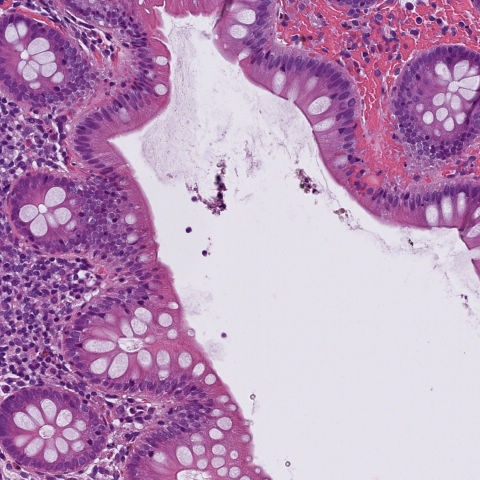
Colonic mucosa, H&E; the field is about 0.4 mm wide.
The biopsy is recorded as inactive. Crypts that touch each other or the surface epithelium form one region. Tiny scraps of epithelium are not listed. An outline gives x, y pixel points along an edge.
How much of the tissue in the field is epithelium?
About 65%.
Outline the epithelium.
(3, 16) (2, 91) (34, 109) (86, 101) (70, 134) (74, 168) (68, 176) (41, 170) (22, 177) (9, 196) (9, 217) (34, 247) (88, 256) (97, 269) (97, 294) (63, 332) (72, 368) (101, 391) (166, 405) (133, 448) (125, 479) (272, 479) (254, 462) (240, 406) (190, 333) (159, 258) (149, 204) (114, 142) (170, 100) (163, 13) (213, 15) (221, 53) (251, 83) (301, 111) (326, 170) (353, 200) (389, 226) (455, 229) (477, 254) (479, 280) (479, 181) (429, 179) (479, 141) (476, 50) (432, 44) (414, 57) (384, 105) (376, 152) (364, 136) (354, 81) (331, 58) (277, 40) (277, 0) (58, 0) (117, 40) (122, 58) (112, 67) (31, 14)
(327, 1) (334, 7) (341, 10) (356, 11) (365, 9) (383, 0) (327, 0)
(7, 398) (0, 407) (0, 442) (20, 465) (37, 473) (73, 473) (105, 448) (110, 427) (77, 395) (46, 386)